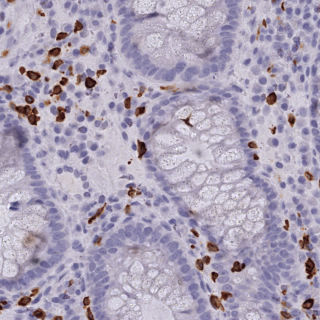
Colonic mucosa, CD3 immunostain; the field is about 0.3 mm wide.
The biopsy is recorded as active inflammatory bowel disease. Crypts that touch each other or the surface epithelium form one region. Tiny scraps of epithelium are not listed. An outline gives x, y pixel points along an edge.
Epithelium:
0,104 0,291 20,293 65,260 70,230 30,131
114,0 121,55 169,87 144,119 139,156 205,239 226,319 297,319 285,306 309,286 281,195 260,171 241,98 220,82 245,0
319,34 316,55 310,67 310,98 308,108 312,142 319,161
88,253 95,319 215,319 186,248 164,227 130,222
Epithelium makes up about 50% of the tissue, in 4 regions, 4 cut by the border.